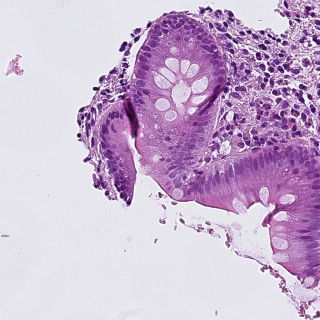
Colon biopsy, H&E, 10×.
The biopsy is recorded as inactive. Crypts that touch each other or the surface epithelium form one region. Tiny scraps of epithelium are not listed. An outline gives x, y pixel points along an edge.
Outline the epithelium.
165,15 140,48 129,92 99,126 101,153 121,197 132,197 138,160 178,202 226,211 272,205 264,221 276,260 319,295 318,161 308,149 291,144 202,168 227,65 201,23 183,12
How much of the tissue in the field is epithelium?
About 50%.